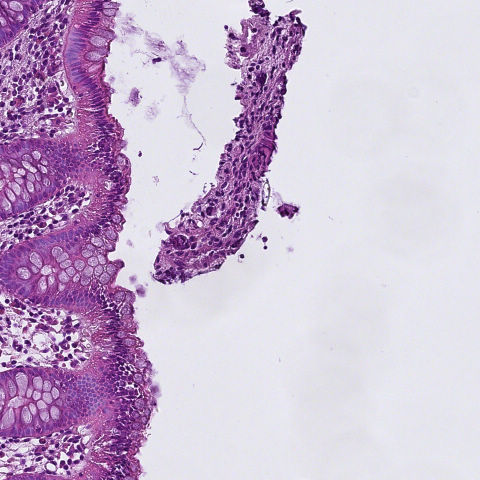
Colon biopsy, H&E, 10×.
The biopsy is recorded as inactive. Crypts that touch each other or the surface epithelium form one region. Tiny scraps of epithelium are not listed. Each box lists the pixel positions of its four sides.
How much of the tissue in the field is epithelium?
About 45%.
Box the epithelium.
left=0, top=0, right=159, bottom=479
left=0, top=0, right=51, bottom=50